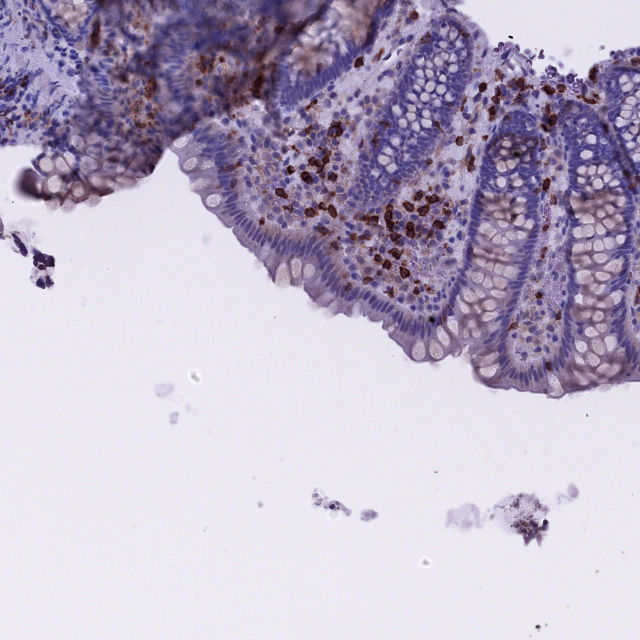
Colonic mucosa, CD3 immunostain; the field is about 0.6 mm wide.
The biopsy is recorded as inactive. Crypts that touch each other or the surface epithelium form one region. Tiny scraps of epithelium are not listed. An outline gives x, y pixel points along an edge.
Epithelium makes up about 55% of the tissue, in 3 regions, 2 cut by the border.
Epithelium:
17,179 31,201 76,207 137,184 168,150 203,207 272,283 301,289 333,316 379,324 417,364 463,357 474,380 490,390 548,398 639,383 639,338 630,319 639,65 613,63 599,76 606,119 576,99 560,105 557,129 568,150 561,199 566,300 558,344 537,360 519,359 512,341 543,237 538,178 545,142 534,114 510,111 484,146 461,266 441,310 427,315 358,283 330,236 283,228 260,215 245,186 241,141 200,109 194,59 203,49 231,45 259,20 270,19 282,36 268,92 294,110 369,52 399,0 153,0 158,21 146,56 159,142 131,149 118,109 120,65 110,55 96,57 84,69 85,101
37,0 53,28 65,41 76,46 87,37 105,0
462,19 439,16 407,57 369,126 350,191 354,202 375,207 397,194 429,164 452,128 475,59 475,41